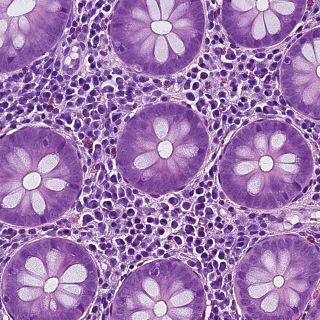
Colonic mucosa, H&E; the field is about 0.3 mm wide.
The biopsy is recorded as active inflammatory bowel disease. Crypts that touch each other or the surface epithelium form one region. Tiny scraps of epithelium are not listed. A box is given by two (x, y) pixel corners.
Epithelium makes up about 50% of the tissue, in 10 regions, 8 cut by the border.
Epithelium:
(0, 127)-(83, 227)
(0, 0)-(74, 74)
(110, 0)-(206, 77)
(116, 103)-(210, 195)
(220, 120)-(314, 211)
(221, 0)-(307, 49)
(281, 28)-(319, 119)
(3, 238)-(98, 319)
(235, 235)-(319, 319)
(110, 260)-(207, 319)